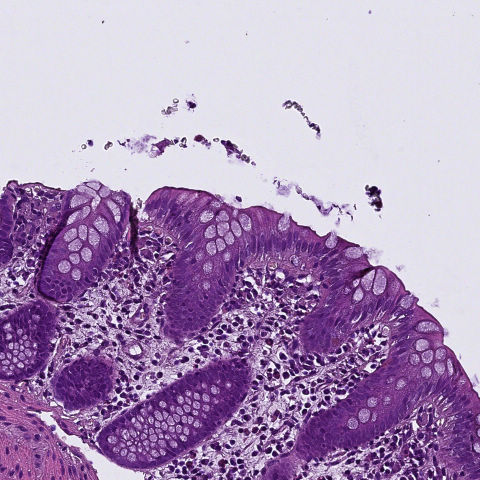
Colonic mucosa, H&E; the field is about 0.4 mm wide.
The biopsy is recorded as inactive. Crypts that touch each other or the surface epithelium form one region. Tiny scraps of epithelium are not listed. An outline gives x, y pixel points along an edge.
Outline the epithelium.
8,193 0,195 0,270 8,264 13,255 14,214 12,198
129,194 108,189 104,183 81,183 65,194 56,225 41,252 35,280 39,294 54,302 67,302 95,283 133,213
149,197 147,216 179,249 162,327 168,339 190,338 208,325 247,267 302,271 320,284 318,304 300,333 312,352 328,353 361,326 388,330 387,358 303,427 280,465 284,477 302,463 366,445 429,406 448,424 441,461 454,479 479,479 479,395 444,342 444,327 393,272 373,265 357,244 320,235 261,205 236,208 187,187 166,186
49,305 41,301 25,304 0,319 1,380 26,380 48,362 58,324
112,364 98,356 76,360 54,378 52,387 56,399 72,412 94,407 108,398 113,390 116,373
249,363 217,360 126,411 98,437 102,453 122,468 143,471 200,445 242,404 252,376
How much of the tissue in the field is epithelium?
About 50%.